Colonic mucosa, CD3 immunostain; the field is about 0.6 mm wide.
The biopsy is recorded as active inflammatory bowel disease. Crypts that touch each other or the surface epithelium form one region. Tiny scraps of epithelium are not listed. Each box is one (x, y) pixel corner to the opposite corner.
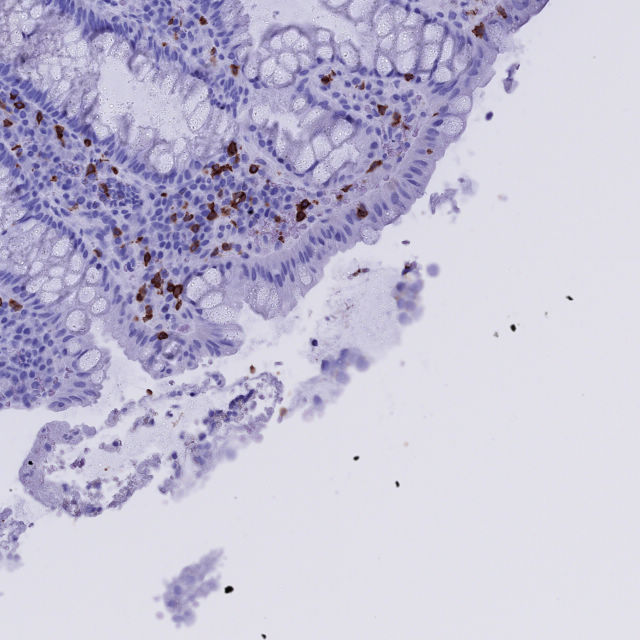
Epithelium:
(0, 0) to (552, 414)
Epithelium makes up about 50% of the tissue, in 1 region, 1 cut by the border.